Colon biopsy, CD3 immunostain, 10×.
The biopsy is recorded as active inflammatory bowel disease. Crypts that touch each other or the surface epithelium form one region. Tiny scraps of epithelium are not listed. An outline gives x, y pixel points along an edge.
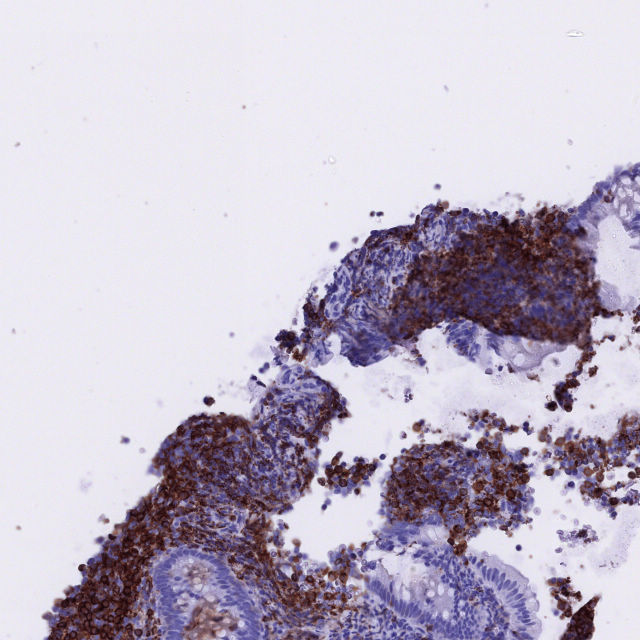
Epithelium:
639,163 619,169 596,184 568,220 568,235 572,241 595,246 600,239 601,224 613,217 636,241 639,250
447,326 448,341 454,351 464,351 469,359 485,367 497,357 514,375 535,370 559,348 556,340 493,331 468,320 454,320
385,527 381,550 403,557 412,549 412,561 426,568 420,579 406,585 380,559 370,562 364,571 365,585 388,606 444,639 473,639 483,615 458,577 459,570 466,569 502,599 511,618 508,639 539,639 543,630 537,616 540,602 528,578 497,556 472,549 464,538 460,514 425,510
153,571 166,639 261,639 259,611 222,558 186,547
Epithelium makes up about 15% of the tissue, in 4 regions, 3 cut by the border.